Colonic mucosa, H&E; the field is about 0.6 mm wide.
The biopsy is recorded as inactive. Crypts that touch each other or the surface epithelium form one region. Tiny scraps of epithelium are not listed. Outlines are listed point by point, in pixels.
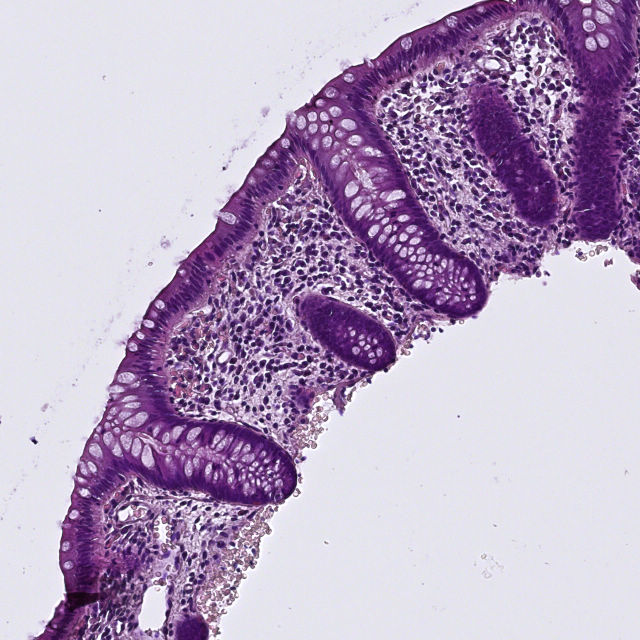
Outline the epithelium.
(639, 0) (484, 0) (347, 68) (287, 117) (282, 134) (219, 213) (214, 231) (180, 264) (126, 343) (102, 419) (78, 461) (61, 526) (64, 598) (37, 639) (70, 639) (94, 600) (104, 566) (103, 509) (131, 479) (250, 507) (280, 503) (294, 492) (296, 467) (272, 439) (232, 422) (183, 417) (173, 408) (166, 358) (175, 327) (205, 303) (225, 264) (255, 236) (265, 209) (302, 168) (311, 167) (346, 225) (411, 296) (457, 320) (485, 306) (489, 294) (481, 272) (441, 238) (376, 118) (379, 99) (401, 80) (465, 55) (502, 23) (545, 18) (560, 33) (582, 86) (571, 137) (578, 231) (590, 242) (612, 233) (621, 215) (615, 137) (620, 95) (637, 59)
(477, 88) (471, 96) (471, 128) (518, 215) (533, 225) (545, 226) (557, 214) (555, 178) (523, 134) (507, 100) (489, 87)
(302, 303) (302, 318) (314, 338) (340, 359) (373, 373) (395, 361) (391, 334) (367, 314) (320, 295) (310, 295)
(178, 622) (176, 626) (176, 639) (207, 639) (209, 636) (209, 629) (199, 616) (186, 616)
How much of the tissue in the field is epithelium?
About 45%.